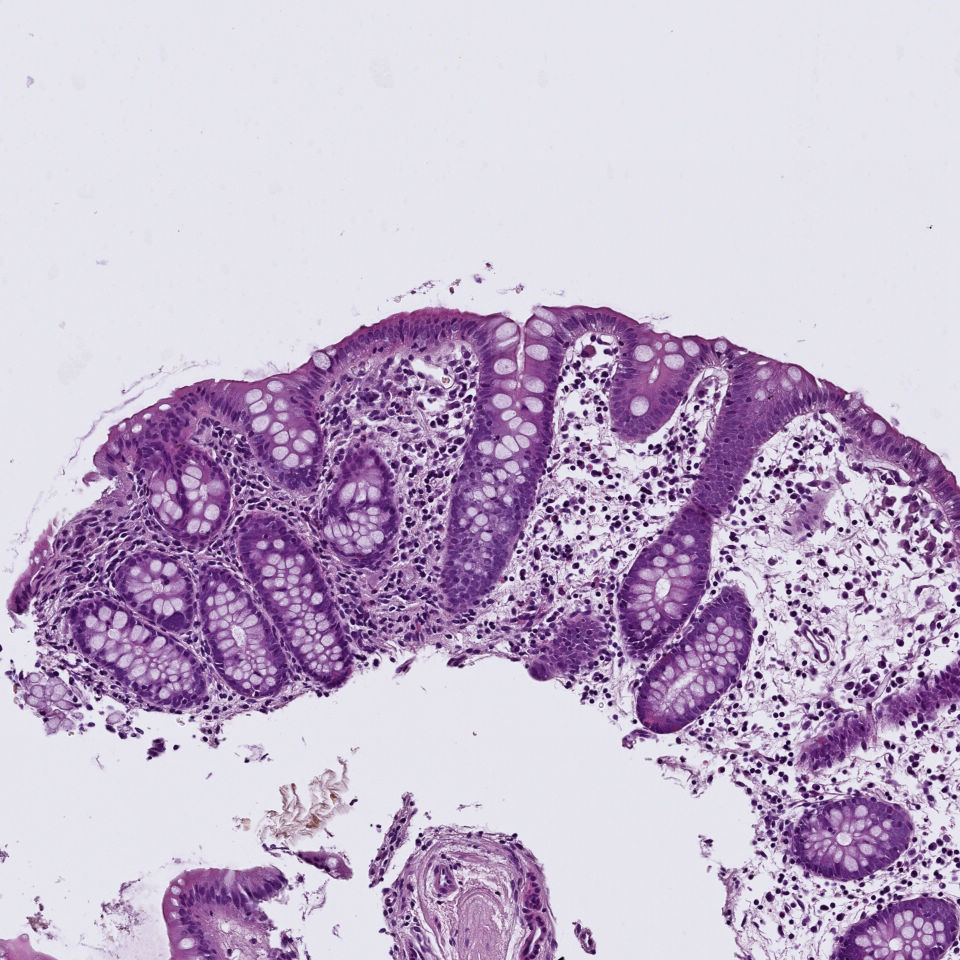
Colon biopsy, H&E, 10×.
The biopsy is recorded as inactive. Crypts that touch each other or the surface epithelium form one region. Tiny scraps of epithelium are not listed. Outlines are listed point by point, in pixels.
Epithelium:
(959, 559) (955, 476) (937, 454) (902, 434) (856, 392) (725, 337) (657, 332) (609, 307) (538, 306) (523, 323) (498, 311) (479, 315) (429, 307) (397, 313) (317, 350) (291, 372) (255, 381) (207, 379) (178, 388) (113, 426) (93, 456) (96, 469) (82, 479) (87, 485) (101, 478) (135, 480) (155, 519) (175, 538) (200, 545) (222, 528) (232, 499) (224, 471) (192, 443) (202, 417) (241, 432) (274, 482) (306, 494) (317, 483) (324, 459) (318, 405) (342, 372) (401, 352) (430, 354) (468, 345) (480, 365) (474, 429) (453, 489) (440, 573) (447, 607) (457, 614) (488, 595) (510, 562) (552, 446) (563, 360) (581, 337) (611, 338) (620, 349) (609, 407) (612, 428) (626, 442) (657, 432) (704, 371) (722, 369) (727, 375) (727, 392) (692, 495) (639, 555) (618, 594) (621, 636) (632, 660) (659, 650) (687, 621) (707, 588) (714, 528) (757, 453) (809, 413) (832, 415) (865, 456) (897, 467) (925, 490) (947, 519)
(368, 445) (347, 453) (317, 523) (322, 542) (357, 569) (382, 563) (389, 556) (401, 520) (393, 475)
(51, 525) (34, 544) (31, 564) (12, 592) (9, 607) (17, 615) (25, 613) (31, 601) (39, 595) (42, 585) (47, 581) (49, 565) (59, 557) (61, 546)
(68, 615) (72, 636) (83, 654) (128, 689) (160, 706) (187, 710) (206, 694) (207, 681) (195, 655) (153, 627) (181, 632) (191, 626) (196, 611) (215, 667) (234, 691) (251, 698) (272, 697) (289, 679) (286, 656) (270, 623) (238, 580) (221, 568) (210, 568) (202, 575) (196, 595) (192, 575) (177, 559) (144, 550) (130, 557) (115, 578) (115, 587) (130, 610) (98, 598) (75, 606)
(252, 514) (238, 543) (247, 575) (302, 671) (327, 688) (340, 687) (354, 658) (319, 564) (280, 518)
(600, 624) (588, 616) (565, 621) (543, 654) (529, 670) (531, 676) (543, 682) (577, 673) (596, 656) (605, 633)
(737, 586) (725, 587) (692, 630) (644, 677) (636, 713) (647, 729) (662, 735) (682, 729) (740, 677) (750, 656) (754, 621) (750, 602)
(24, 676) (24, 699) (46, 722) (60, 726) (78, 707) (79, 700) (74, 688) (55, 670)
(959, 655) (936, 675) (921, 680) (912, 690) (888, 697) (864, 713) (849, 716) (828, 732) (806, 742) (798, 755) (799, 766) (819, 773) (843, 762) (858, 749) (866, 748) (881, 729) (920, 724) (949, 705) (959, 703)
(282, 870) (272, 865) (245, 870) (197, 869) (178, 875) (162, 901) (170, 959) (227, 959) (222, 924) (235, 924) (253, 935) (249, 959) (292, 959) (290, 953) (269, 944) (272, 924) (260, 906) (286, 887)
(295, 853) (297, 860) (312, 866) (335, 880) (349, 880) (353, 876) (348, 857) (344, 853) (335, 853) (323, 848) (317, 851) (298, 850)
(912, 820) (897, 805) (857, 794) (807, 812) (794, 831) (792, 851) (797, 863) (816, 876) (858, 881) (887, 868) (904, 852)
(0, 938) (0, 959) (54, 959) (36, 951) (24, 937)
(958, 914) (935, 897) (890, 904) (854, 924) (834, 959) (941, 959) (956, 940)
Epithelium makes up about 40% of the tissue, in 14 regions, 5 cut by the border.